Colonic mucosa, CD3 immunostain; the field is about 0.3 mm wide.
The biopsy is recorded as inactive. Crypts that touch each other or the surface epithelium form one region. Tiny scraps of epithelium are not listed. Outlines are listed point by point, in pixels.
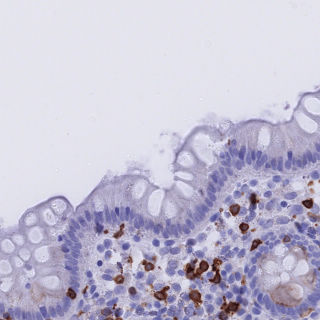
Epithelium:
319,85 299,97 288,119 196,126 174,150 168,186 128,171 106,177 76,205 57,194 29,208 16,225 0,226 0,319 65,319 81,295 92,249 114,232 188,238 245,177 313,173 319,165 319,106 313,113 305,101 319,101
270,233 247,263 249,287 274,317 306,315 319,304 319,250 301,235
Epithelium makes up about 60% of the tissue, in 2 regions, 2 cut by the border.